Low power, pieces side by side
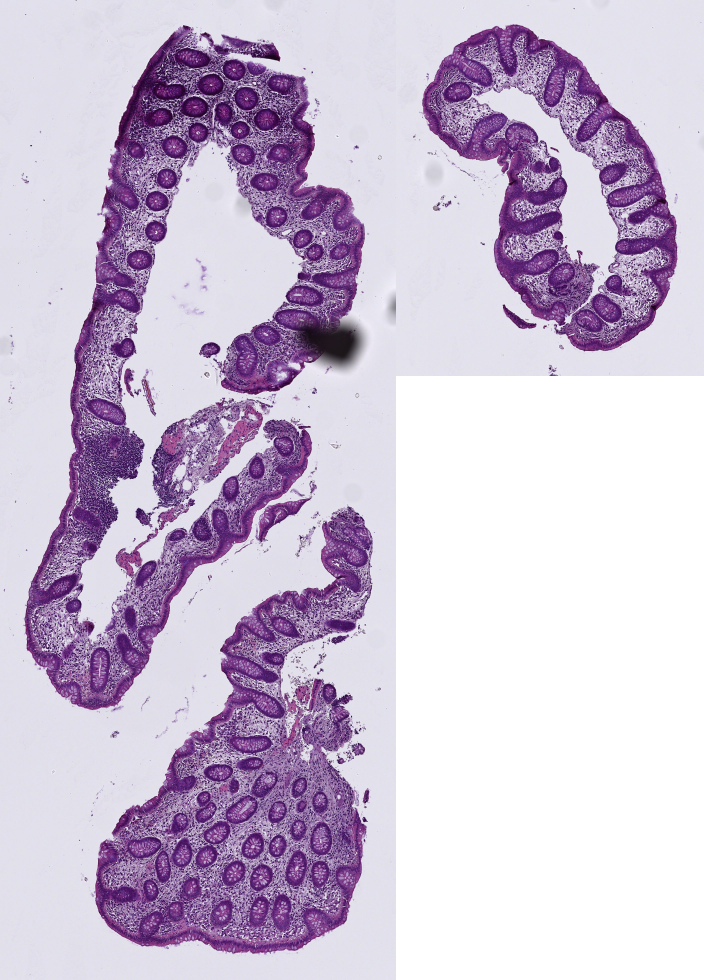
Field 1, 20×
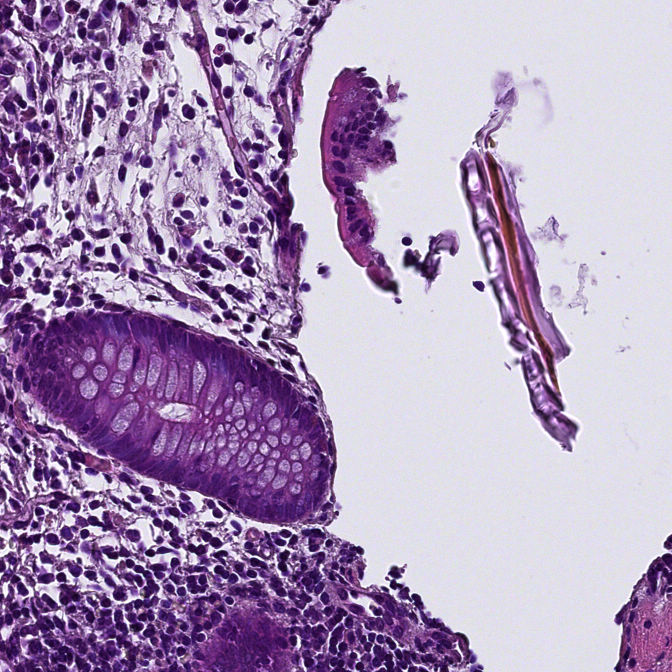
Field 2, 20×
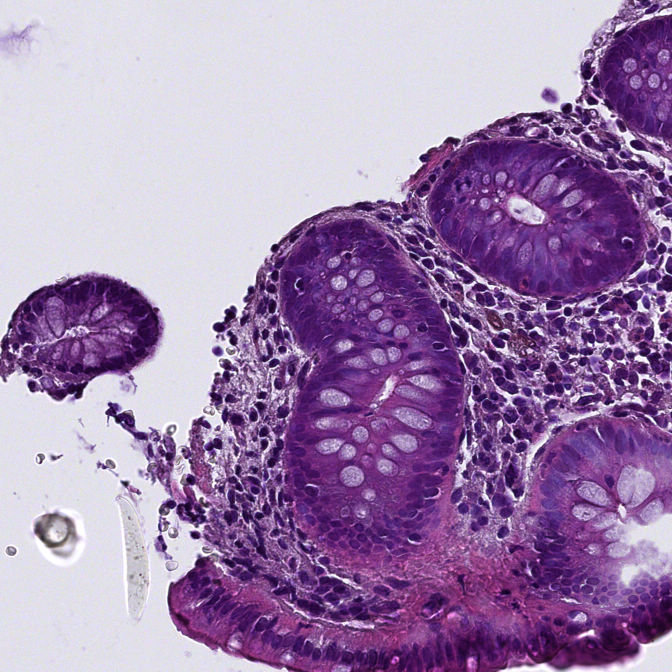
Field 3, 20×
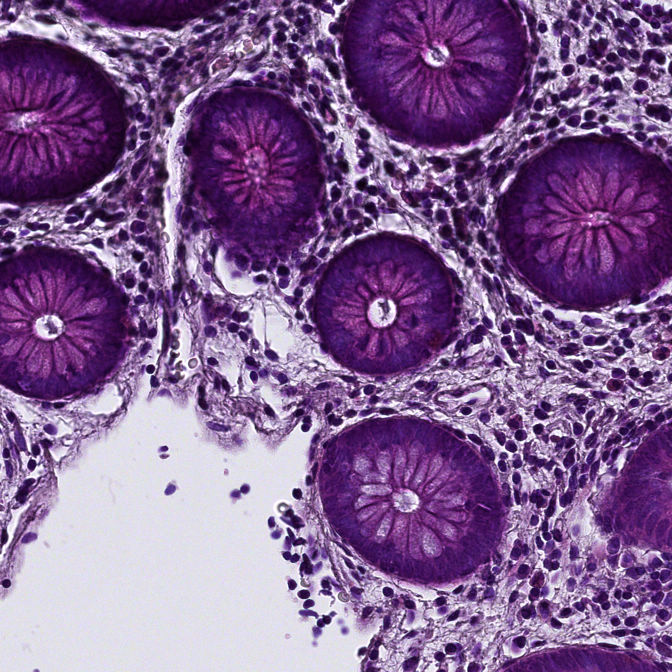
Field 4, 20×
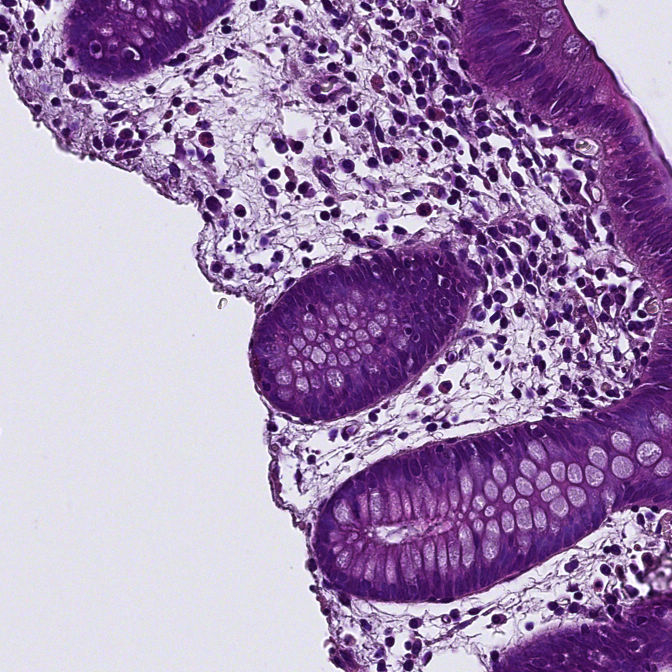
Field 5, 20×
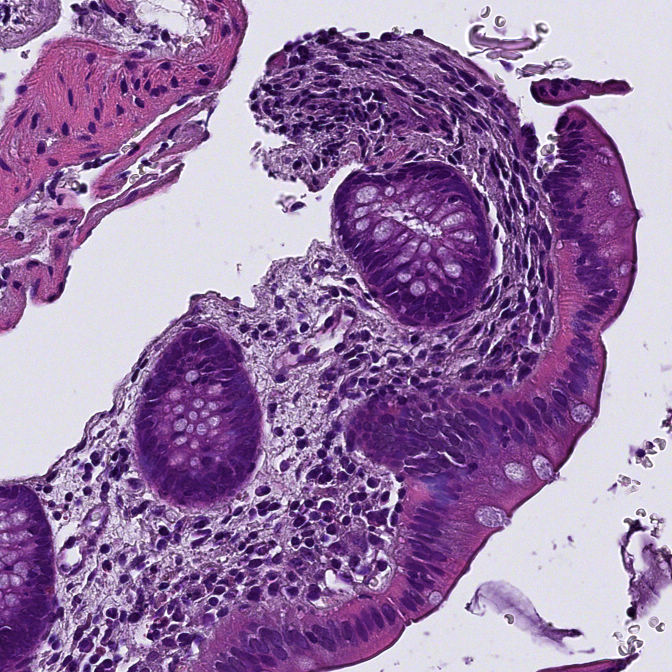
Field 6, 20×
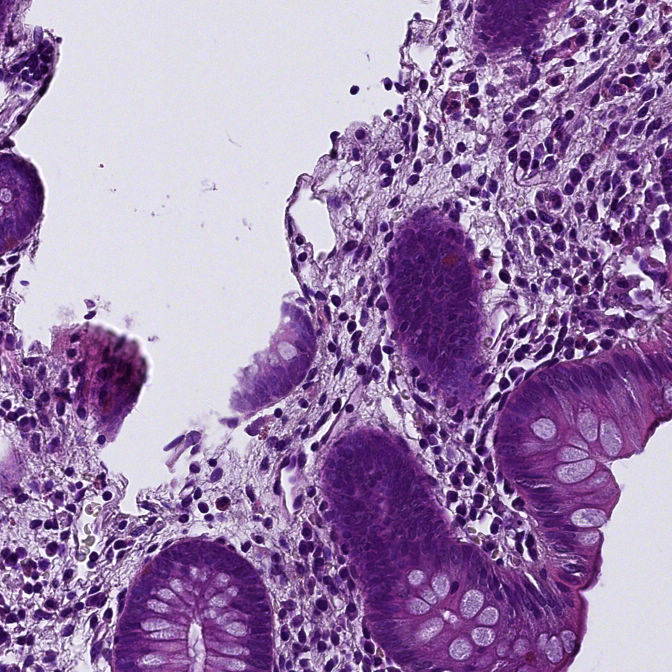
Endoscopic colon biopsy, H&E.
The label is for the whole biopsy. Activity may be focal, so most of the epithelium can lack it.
No active colitis: no neutrophils within the epithelium.